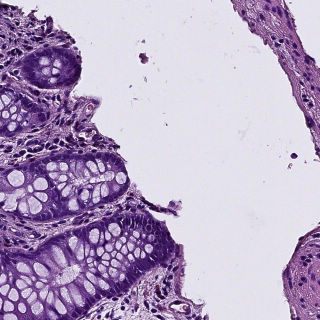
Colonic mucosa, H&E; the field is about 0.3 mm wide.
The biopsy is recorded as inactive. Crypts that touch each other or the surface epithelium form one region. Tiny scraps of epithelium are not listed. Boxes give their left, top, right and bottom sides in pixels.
Epithelium:
left=0, top=86, right=49, bottom=139
left=22, top=46, right=82, bottom=90
left=0, top=213, right=176, bottom=319
left=0, top=151, right=131, bottom=224
Epithelium makes up about 45% of the tissue, in 4 regions, 3 cut by the border.